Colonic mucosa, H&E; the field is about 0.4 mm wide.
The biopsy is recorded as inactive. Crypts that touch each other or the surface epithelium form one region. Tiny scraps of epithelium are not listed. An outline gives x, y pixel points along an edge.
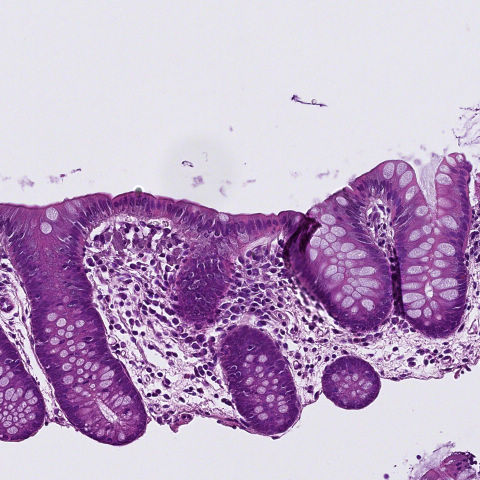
Epithelium:
471,163 460,153 445,157 430,199 410,164 388,160 306,212 232,214 140,190 45,206 0,203 0,241 25,287 35,354 77,430 114,447 139,439 148,424 138,390 108,347 85,269 92,233 114,219 168,221 199,242 176,286 175,308 188,323 215,318 235,258 269,239 346,329 373,331 394,306 424,336 449,337 468,304; excluding 375,203 383,203 391,215 395,249 392,266 388,264 384,254 375,244 368,227 368,211
0,326 0,440 17,443 34,436 41,429 46,418 46,403 38,384
242,327 221,343 218,352 228,389 248,428 271,431 272,435 283,433 300,412 288,362 269,336
345,356 326,368 322,377 322,388 325,395 337,406 348,411 357,411 370,405 377,398 382,384 377,372 368,362 356,356
479,462 470,453 457,451 420,479 479,479
Epithelium makes up about 55% of the tissue, in 5 regions, 3 cut by the border.